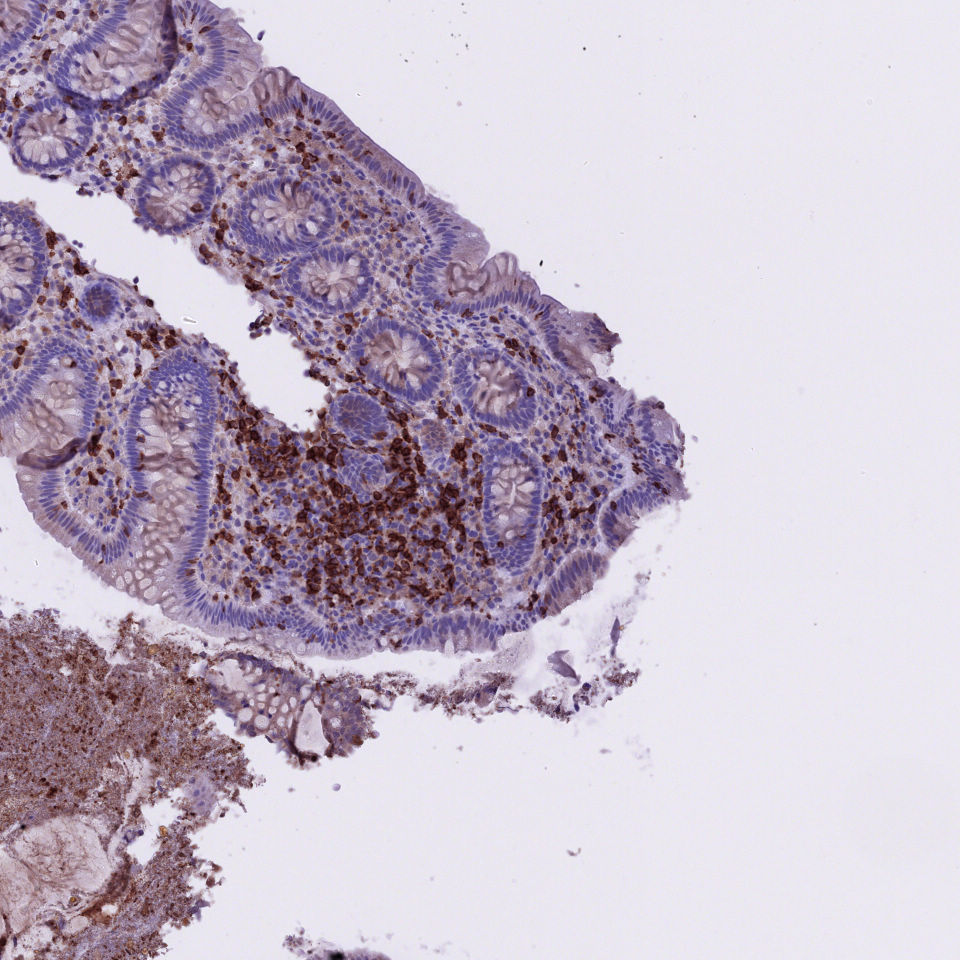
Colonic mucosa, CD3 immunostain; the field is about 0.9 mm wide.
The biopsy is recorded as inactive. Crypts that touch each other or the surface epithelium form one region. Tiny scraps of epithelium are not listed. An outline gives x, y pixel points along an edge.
Epithelium makes up about 40% of the tissue, in 13 regions, 4 cut by the border.
Epithelium:
(110, 0) (107, 15) (56, 57) (53, 93) (18, 115) (10, 144) (24, 169) (47, 172) (75, 165) (91, 143) (95, 116) (152, 88) (158, 74) (169, 73) (178, 61) (182, 35) (195, 33) (204, 59) (164, 96) (161, 133) (195, 151) (218, 151) (290, 118) (321, 128) (428, 228) (432, 249) (417, 266) (414, 290) (447, 314) (471, 316) (504, 307) (520, 312) (589, 391) (601, 430) (632, 462) (634, 478) (604, 509) (600, 534) (608, 550) (574, 556) (543, 590) (524, 595) (499, 615) (458, 613) (424, 621) (389, 605) (336, 625) (280, 592) (269, 605) (248, 608) (219, 597) (200, 577) (219, 408) (206, 360) (179, 349) (155, 364) (134, 394) (124, 446) (131, 495) (119, 528) (105, 535) (70, 505) (64, 490) (66, 465) (101, 410) (101, 370) (85, 349) (58, 336) (36, 347) (18, 385) (0, 405) (0, 457) (14, 460) (22, 497) (37, 524) (107, 586) (157, 605) (178, 624) (265, 649) (270, 656) (348, 661) (385, 651) (494, 652) (506, 634) (517, 635) (589, 594) (638, 523) (684, 490) (679, 468) (684, 438) (662, 403) (643, 401) (632, 388) (598, 372) (594, 360) (610, 354) (613, 334) (597, 318) (543, 293) (515, 256) (491, 257) (480, 227) (330, 98) (283, 68) (265, 67) (262, 49) (232, 10) (209, 0)
(53, 0) (0, 0) (0, 63) (28, 43)
(22, 202) (0, 202) (0, 326) (15, 323) (33, 305) (53, 245) (50, 228)
(169, 156) (150, 167) (136, 186) (136, 215) (142, 226) (161, 235) (191, 234) (205, 254) (207, 229) (201, 222) (215, 199) (216, 175) (194, 157)
(249, 185) (235, 207) (232, 223) (239, 240) (264, 253) (269, 265) (301, 252) (286, 280) (291, 292) (311, 308) (327, 314) (358, 308) (373, 285) (372, 269) (357, 250) (320, 246) (336, 219) (331, 202) (308, 182) (288, 176) (262, 177)
(98, 283) (85, 291) (83, 295) (83, 313) (85, 317) (95, 325) (103, 326) (108, 322) (113, 310) (117, 306) (119, 294) (109, 284)
(376, 316) (353, 339) (350, 354) (358, 371) (375, 388) (410, 402) (429, 400) (447, 375) (441, 354) (422, 332)
(464, 352) (454, 364) (453, 385) (471, 415) (499, 429) (527, 430) (536, 417) (537, 401) (525, 370) (495, 347)
(330, 401) (330, 415) (338, 427) (349, 435) (381, 441) (388, 432) (387, 418) (381, 408) (368, 398) (346, 395)
(339, 457) (336, 467) (348, 485) (352, 485) (363, 492) (374, 488) (384, 481) (384, 472) (381, 466) (374, 460) (351, 451) (345, 452)
(493, 439) (482, 448) (479, 537) (491, 563) (516, 571) (536, 554) (545, 476) (522, 444)
(208, 667) (206, 685) (215, 703) (250, 737) (263, 736) (308, 756) (298, 743) (310, 734) (311, 708) (318, 710) (322, 733) (335, 753) (360, 745) (368, 734) (370, 721) (353, 689) (313, 683) (267, 658) (236, 649) (221, 653)
(390, 959) (379, 953) (366, 950) (353, 952) (323, 951) (310, 959)